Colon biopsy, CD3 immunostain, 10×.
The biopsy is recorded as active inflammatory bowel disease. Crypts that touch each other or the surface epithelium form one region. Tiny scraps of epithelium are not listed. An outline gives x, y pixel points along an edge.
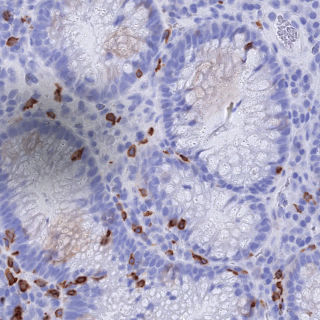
Epithelium makes up about 65% of the tissue, in 4 regions, 4 cut by the border.
Epithelium:
(258, 30) (213, 21) (184, 32) (158, 78) (162, 138) (133, 165) (148, 204) (208, 266) (138, 240) (66, 125) (20, 117) (0, 132) (4, 243) (24, 272) (63, 291) (61, 319) (258, 318) (242, 263) (272, 232) (266, 197) (292, 132) (289, 80); excluding (244, 114) (241, 124) (241, 129) (245, 139) (243, 143) (225, 143) (217, 149) (215, 149) (212, 145) (207, 145) (214, 137) (218, 136) (222, 132) (229, 131) (233, 127) (233, 124) (230, 121) (230, 117) (233, 113) (240, 111)
(39, 4) (30, 27) (31, 47) (78, 98) (91, 103) (115, 100) (152, 68) (164, 33) (152, 0) (44, 0); excluding (78, 20) (90, 26) (99, 24) (104, 29) (104, 40) (94, 56) (87, 53) (80, 46) (80, 42) (75, 40) (79, 35) (80, 25) (77, 24)
(319, 115) (312, 128) (309, 149) (309, 168) (319, 190)
(319, 249) (301, 253) (287, 273) (284, 285) (288, 319) (319, 319)